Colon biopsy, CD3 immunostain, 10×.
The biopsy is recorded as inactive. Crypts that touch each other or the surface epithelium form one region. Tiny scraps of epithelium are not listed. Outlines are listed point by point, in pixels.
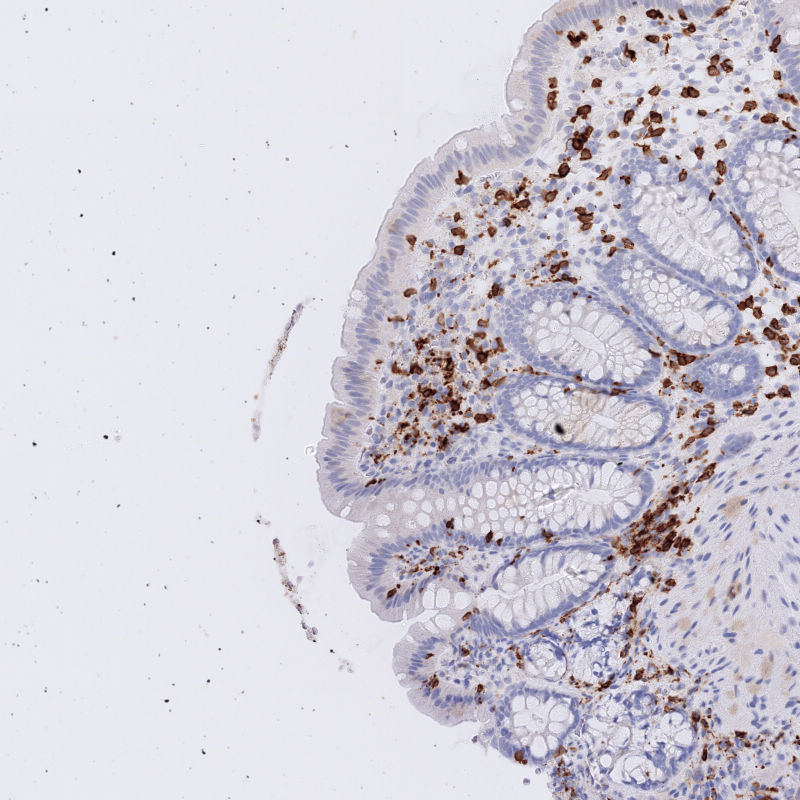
Epithelium:
560,0 522,38 504,84 504,125 462,130 433,160 423,159 376,235 342,316 346,354 332,366 336,401 325,409 317,481 333,515 364,524 346,570 380,619 416,617 433,592 435,630 416,622 392,650 392,668 418,711 449,727 480,722 474,742 522,766 552,763 580,730 605,781 654,792 700,748 701,725 687,708 642,687 598,701 585,720 580,697 561,688 566,651 546,637 524,646 528,678 502,694 448,684 439,659 525,638 587,605 613,576 618,557 603,540 633,524 656,490 650,468 630,458 652,450 672,425 669,404 651,392 665,370 659,343 695,359 684,384 698,397 725,404 761,387 766,368 742,339 743,313 730,299 750,292 763,262 799,285 799,235 780,200 786,187 799,196 799,134 759,123 743,133 722,165 734,212 679,159 624,149 610,177 624,238 598,267 605,290 538,284 503,303 498,326 527,368 502,383 499,417 512,434 555,455 370,480 356,465 399,319 399,286 450,190 537,151 551,124 554,73 580,33 641,12 716,19 732,0; excluding 552,700 554,704 548,713 547,719 544,720 537,716 534,719 536,722 543,724 543,728 540,728 538,731 533,732 525,726 515,725 514,717 517,714 526,712 528,710 527,700 529,698 534,698 539,703 543,704 549,700; excluding 393,575 401,558 408,552 446,545 479,553 513,554 497,567 486,583 479,586 461,566 441,567 408,585 399,584; excluding 563,496 571,489 579,491 584,490 587,492 592,489 608,491 613,499 607,505 600,505 592,502 585,502 581,500 578,495 572,494 566,499 564,499; excluding 577,330 590,332 604,345 606,352 604,354 596,352 597,359 591,365 589,364 589,356 593,350 586,348 580,343 576,334; excluding 666,316 668,314 676,314 677,312 681,313 683,309 691,309 702,317 705,324 701,331 696,331 688,327 683,314 680,324 678,324 678,321 675,319 667,321; excluding 673,257 674,252 683,242 686,241 686,239 683,235 684,232 687,234 693,242 697,241 704,248 707,248 707,242 704,240 705,238 707,238 711,245 713,252 717,254 715,257 708,260 700,252 697,252 693,246 691,246 687,243 686,244 686,250 682,256 679,259
756,0 761,38 799,103 799,38 797,43 786,40 790,30 799,31 799,0
Epithelium makes up about 50% of the tissue, in 2 regions, 2 cut by the border.